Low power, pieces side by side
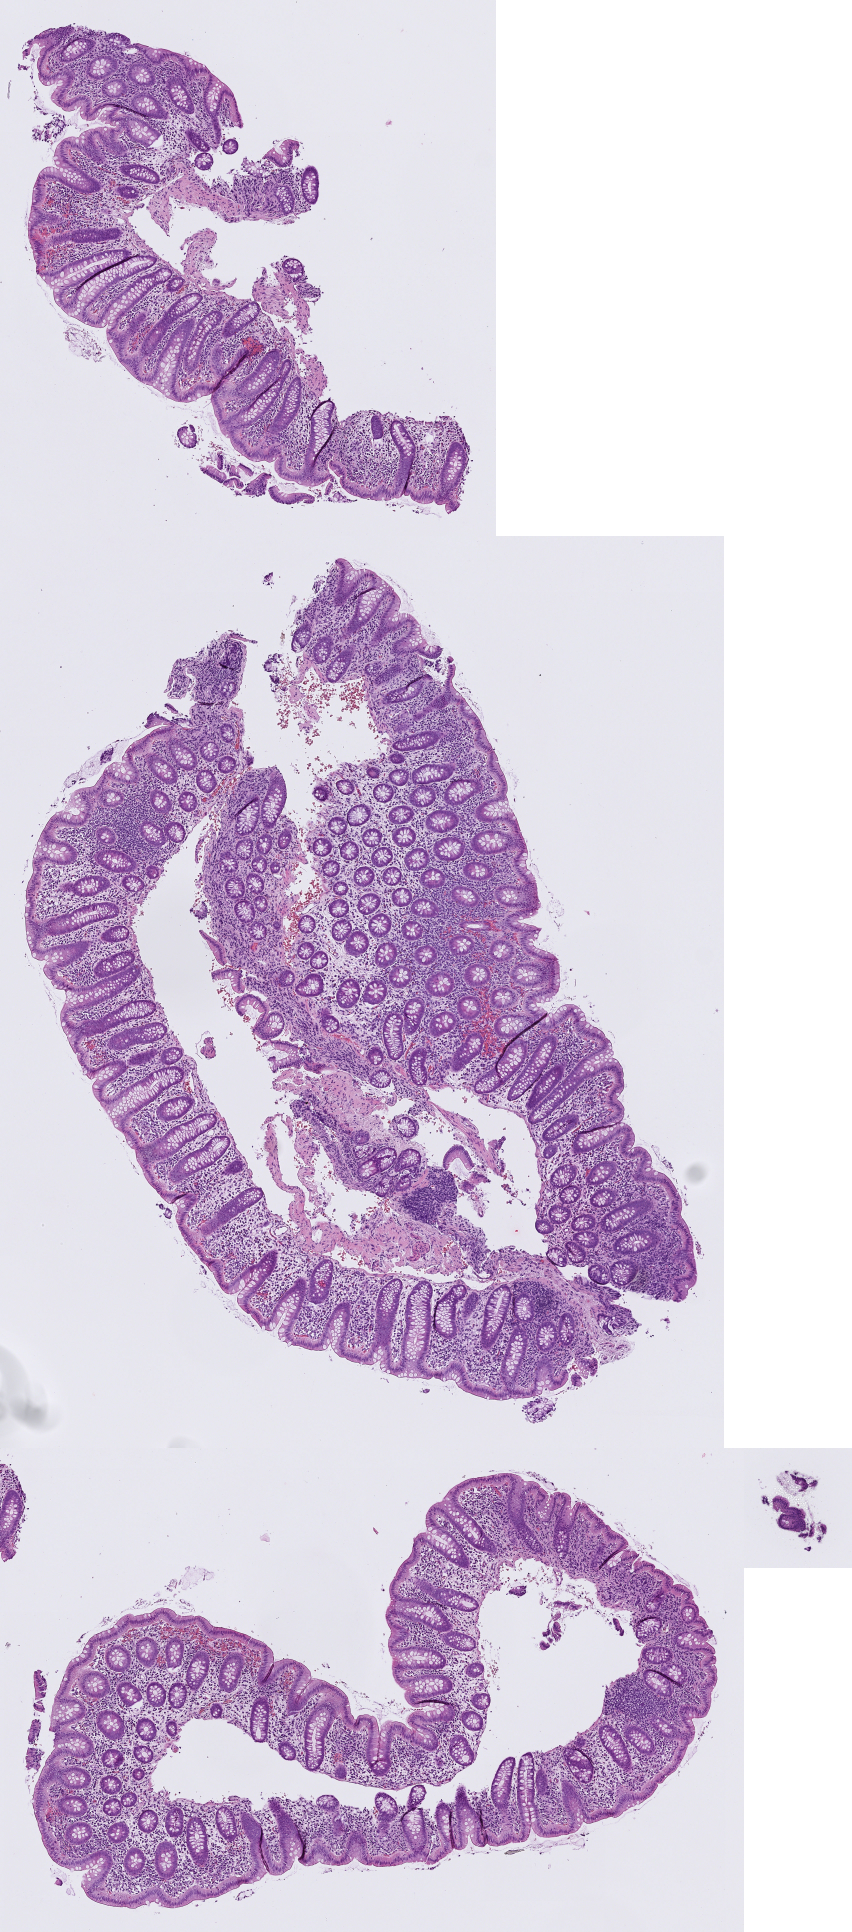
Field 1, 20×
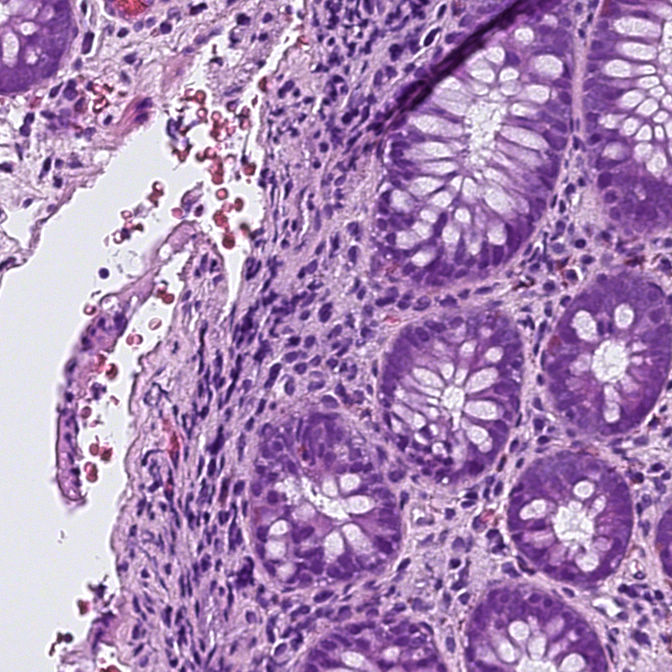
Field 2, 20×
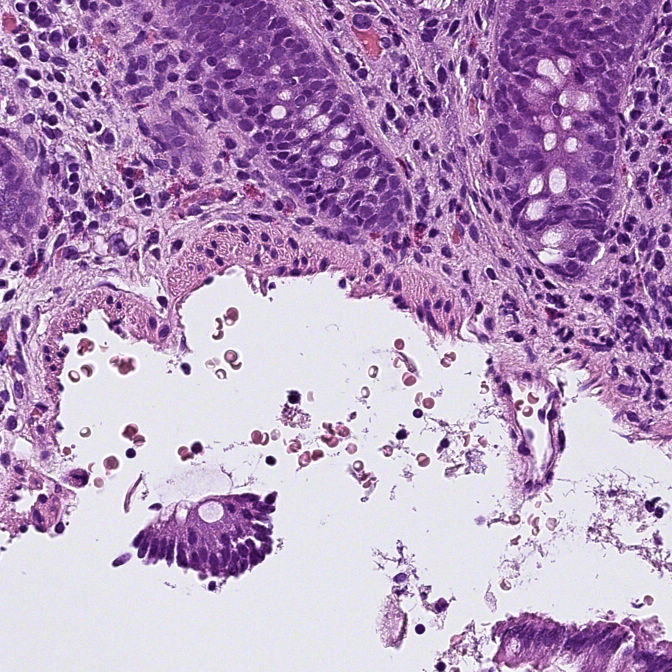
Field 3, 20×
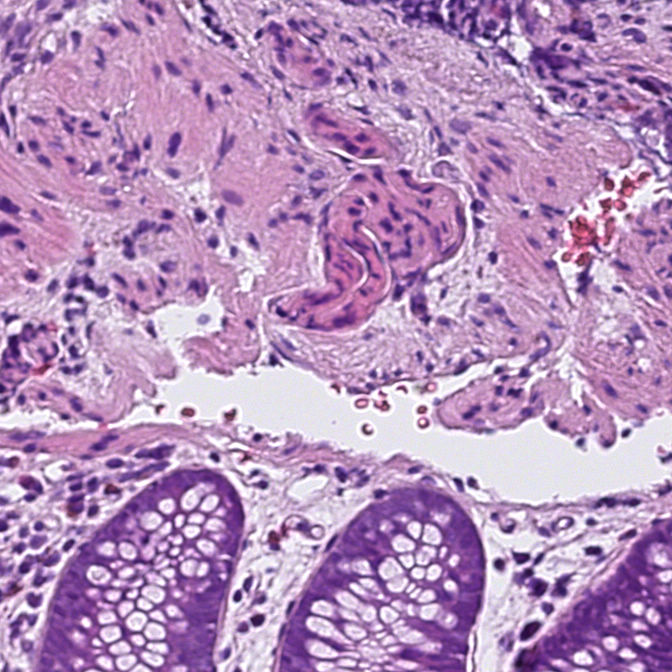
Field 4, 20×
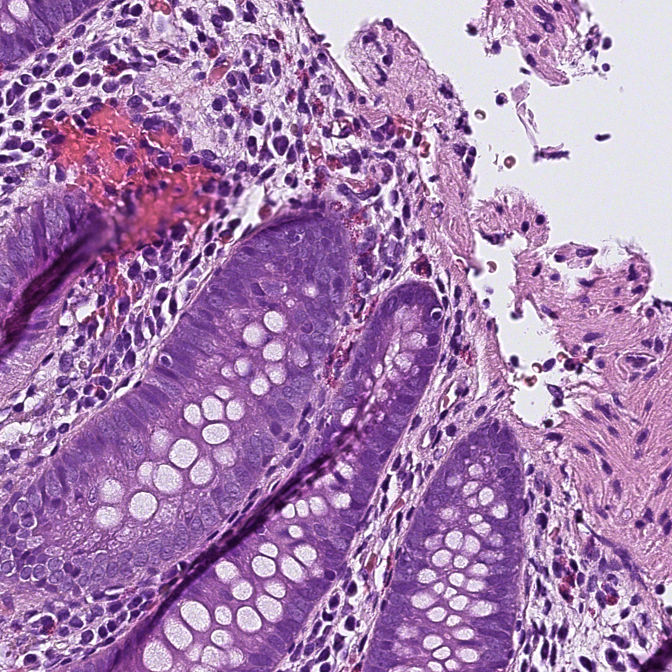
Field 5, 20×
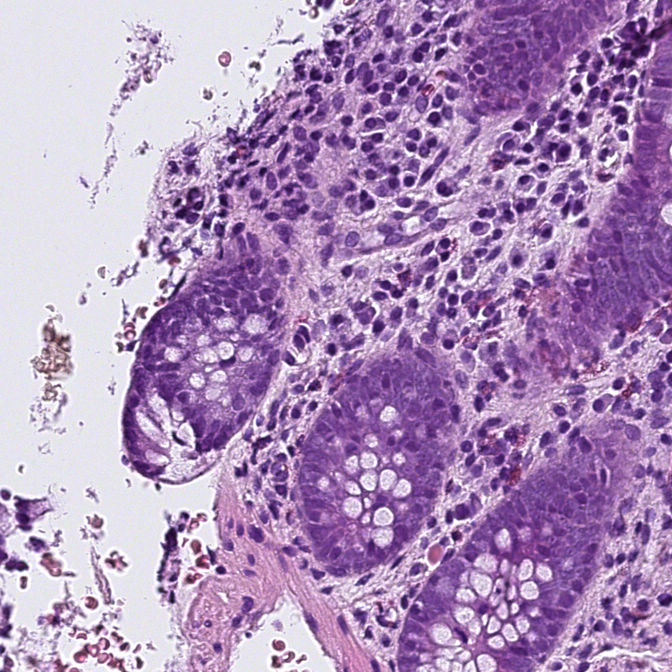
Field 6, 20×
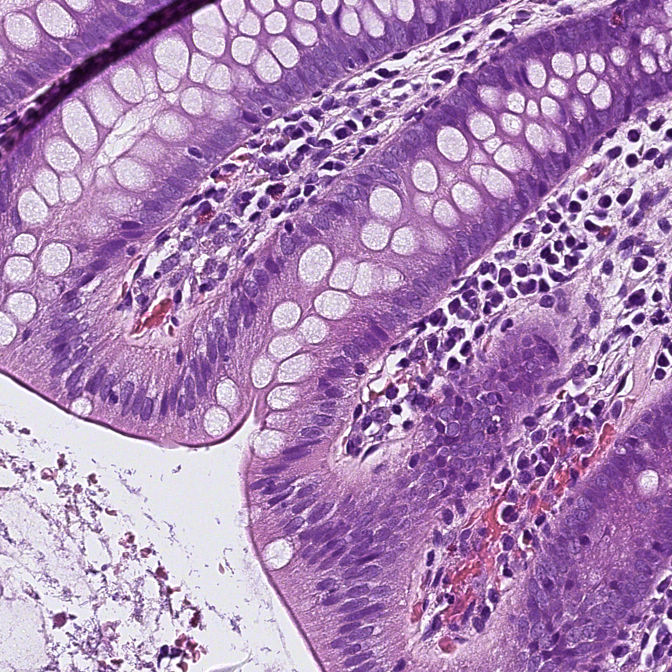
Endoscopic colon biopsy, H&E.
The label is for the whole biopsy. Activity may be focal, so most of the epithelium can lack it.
No active colitis: no neutrophils within the epithelium.